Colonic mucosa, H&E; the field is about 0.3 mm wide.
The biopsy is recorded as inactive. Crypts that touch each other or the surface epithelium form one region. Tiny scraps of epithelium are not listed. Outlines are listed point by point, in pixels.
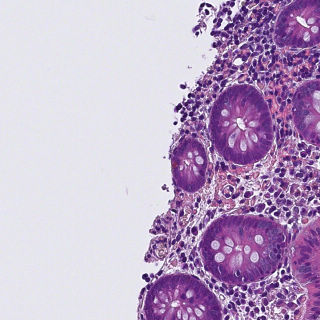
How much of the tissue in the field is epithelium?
About 40%.
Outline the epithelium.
(234, 85) (213, 105) (209, 133) (212, 143) (226, 160) (247, 166) (268, 153) (274, 138) (274, 124) (260, 92) (249, 85)
(319, 0) (297, 0) (282, 11) (276, 26) (276, 38) (281, 45) (291, 49) (307, 49) (319, 44)
(310, 81) (295, 93) (292, 117) (302, 138) (319, 148) (319, 81)
(188, 138) (171, 155) (171, 173) (177, 187) (186, 192) (196, 192) (207, 182) (212, 165) (202, 143)
(207, 229) (200, 243) (205, 265) (218, 279) (235, 285) (270, 275) (289, 246) (284, 228) (265, 217) (224, 216)
(319, 218) (299, 235) (291, 257) (293, 271) (308, 296) (302, 319) (319, 319)
(144, 303) (147, 319) (222, 319) (216, 296) (189, 274) (162, 277) (149, 289)